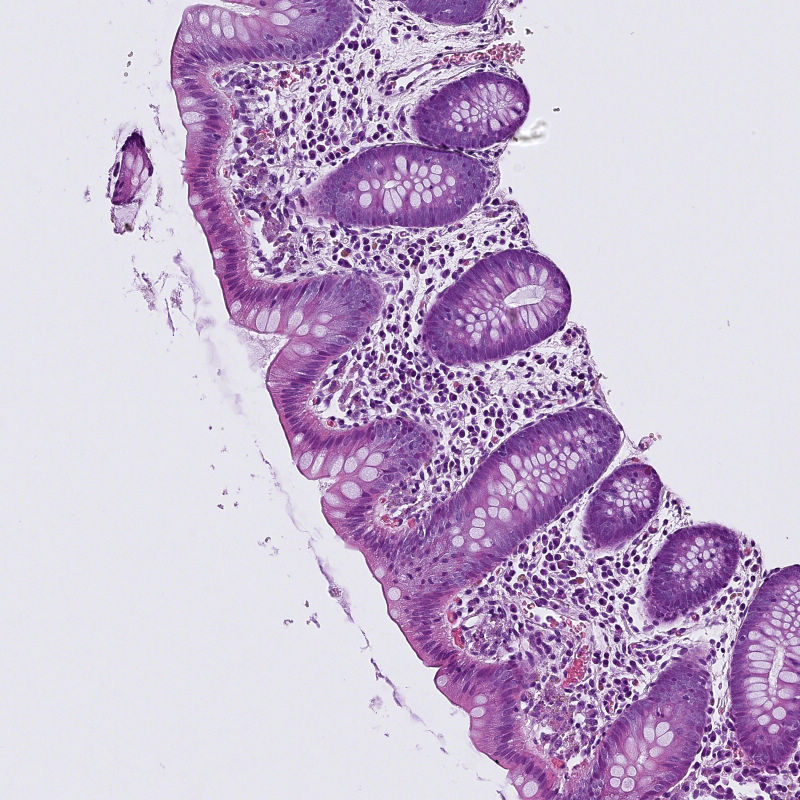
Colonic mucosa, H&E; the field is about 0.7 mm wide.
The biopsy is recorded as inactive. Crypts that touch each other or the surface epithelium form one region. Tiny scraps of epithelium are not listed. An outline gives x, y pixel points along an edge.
Epithelium:
190,7 170,56 170,83 186,129 188,203 230,318 256,333 286,338 267,371 267,390 300,473 330,482 321,499 328,523 363,555 389,615 419,659 436,669 436,687 468,715 475,746 507,771 519,799 659,798 685,776 702,742 710,679 695,661 676,659 609,729 592,765 563,781 523,731 529,671 514,661 478,661 457,649 446,630 445,611 455,595 604,474 622,445 620,425 588,407 551,414 510,437 422,524 392,529 378,522 379,499 430,460 434,438 402,417 331,430 313,413 310,399 329,366 375,321 382,291 356,274 276,283 251,271 247,241 221,185 220,159 231,129 224,99 211,83 216,69 294,62 332,46 353,22 347,0 219,0 248,14 219,5
527,88 492,71 449,83 423,99 412,116 420,144 361,152 311,191 305,209 319,219 365,228 429,229 465,218 483,198 487,174 478,161 450,149 481,149 513,137 530,110
392,0 402,3 411,12 426,20 452,27 471,24 479,20 485,14 491,1
138,133 134,133 127,139 121,149 121,159 115,166 113,201 122,206 131,204 145,183 145,178 150,177 154,171 145,141
562,271 526,249 482,259 436,301 423,325 423,341 454,366 496,362 541,343 564,326 572,292
649,465 636,462 619,467 593,495 582,531 597,549 623,545 658,512 663,486
732,530 704,524 680,529 668,537 652,562 646,582 645,610 651,619 662,625 677,621 729,583 741,551
799,565 784,568 756,591 730,664 730,716 745,754 767,770 786,762 799,742
Epithelium makes up about 50% of the tissue, in 8 regions, 3 cut by the border.